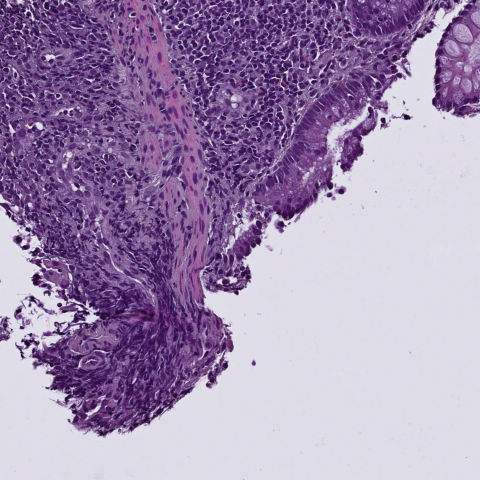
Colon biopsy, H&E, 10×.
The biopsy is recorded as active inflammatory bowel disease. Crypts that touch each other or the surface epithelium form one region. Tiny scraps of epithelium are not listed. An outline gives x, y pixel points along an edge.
Epithelium makes up about 15% of the tissue, in 4 regions, 2 cut by the border.
Epithelium:
391,75 383,71 356,71 335,84 306,111 277,170 260,182 253,193 255,202 266,215 288,219 301,214 330,185 334,172 329,142 331,132 366,111 364,120 338,140 342,147 340,167 344,172 352,168 363,154 363,139 378,124 379,113 389,110 390,106 383,96 394,82
354,27 365,36 374,38 387,37 414,23 430,0 348,0
479,0 471,0 448,25 435,53 433,101 458,116 479,102
261,222 241,235 231,249 223,250 215,257 214,263 204,273 204,282 208,288 234,293 249,283 251,275 245,261 262,243 264,232